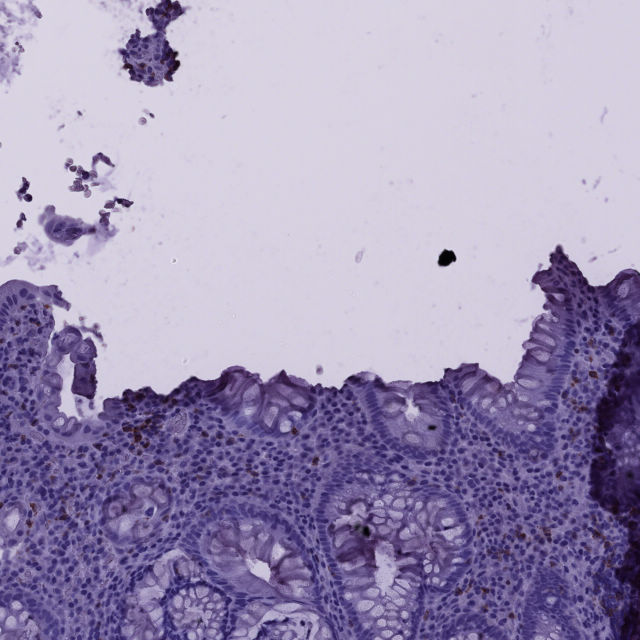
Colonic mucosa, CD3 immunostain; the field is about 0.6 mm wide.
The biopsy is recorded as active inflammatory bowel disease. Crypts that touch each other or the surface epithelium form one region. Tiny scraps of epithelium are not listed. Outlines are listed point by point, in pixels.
Epithelium makes up about 45% of the tissue, in 13 regions, 8 cut by the border.
Epithelium:
56,285 39,286 12,280 0,287 0,355 12,323 23,312 40,302 50,302 66,309 70,307
69,325 53,340 52,353 35,387 36,405 43,421 58,437 74,442 95,442 105,438 122,423 124,411 115,398 107,399 103,409 94,417 79,418 61,410 63,367 67,360 74,365 74,393 92,400 97,387 96,347 91,339 82,336 79,328
199,384 203,399 221,420 261,438 293,439 317,410 311,386 294,376 279,375 263,382 234,366 217,379
345,380 358,391 371,427 387,448 417,461 448,449 453,407 436,381 387,383 370,371
553,269 538,271 530,280 544,296 544,312 532,323 511,382 503,383 477,363 444,370 459,404 480,429 527,464 544,462 555,453 559,402 579,336 574,298
632,267 600,287 608,313 630,330 634,341 621,405 604,436 601,493 618,511 639,505 639,270
18,494 8,494 0,499 0,551 17,546 28,535 32,524 32,514
165,482 153,476 137,476 116,486 100,509 100,526 112,543 138,545 160,534 173,506 173,492
340,637 319,570 292,524 230,500 203,513 175,555 123,584 109,639
343,445 315,504 338,600 356,639 417,639 428,603 472,564 471,521 449,492 376,451
0,593 0,639 63,639 62,624 39,599 25,591
439,639 510,639 500,627 479,614 464,614 453,619 444,627
542,567 533,576 524,599 521,639 584,639 573,610 568,574 555,565